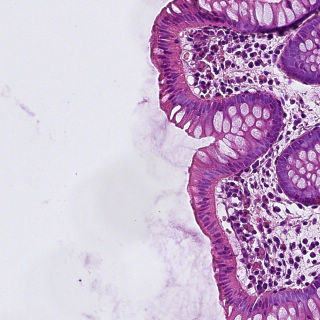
Colonic mucosa, H&E; the field is about 0.3 mm wide.
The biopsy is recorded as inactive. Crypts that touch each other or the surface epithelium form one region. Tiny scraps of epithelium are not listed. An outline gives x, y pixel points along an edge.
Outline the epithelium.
174,0 154,22 150,58 158,71 159,104 168,119 193,138 213,138 192,157 187,191 209,242 225,317 319,319 319,274 303,288 250,292 240,279 219,215 220,183 247,170 278,140 285,125 279,100 264,91 201,98 191,89 182,61 183,35 205,25 253,36 281,37 296,31 280,67 291,79 319,86 319,0
319,127 295,139 276,161 280,188 293,201 308,207 319,206
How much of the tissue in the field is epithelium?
About 50%.